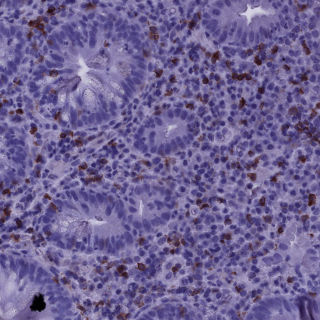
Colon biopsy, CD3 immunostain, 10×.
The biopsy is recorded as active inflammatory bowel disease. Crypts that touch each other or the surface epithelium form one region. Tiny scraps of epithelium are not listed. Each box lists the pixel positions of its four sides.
Epithelium:
left=0, top=124, right=29, bottom=200
left=0, top=23, right=29, bottom=90
left=28, top=12, right=153, bottom=129
left=133, top=105, right=199, bottom=155
left=201, top=0, right=297, bottom=49
left=0, top=253, right=75, bottom=319
left=42, top=182, right=177, bottom=255
left=137, top=304, right=202, bottom=319
left=245, top=294, right=319, bottom=319
Epithelium makes up about 35% of the tissue, in 9 regions, 6 cut by the border.